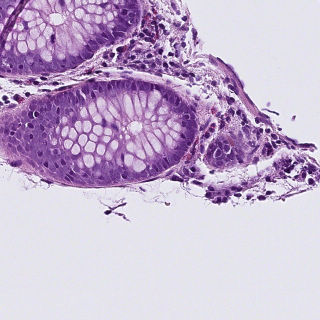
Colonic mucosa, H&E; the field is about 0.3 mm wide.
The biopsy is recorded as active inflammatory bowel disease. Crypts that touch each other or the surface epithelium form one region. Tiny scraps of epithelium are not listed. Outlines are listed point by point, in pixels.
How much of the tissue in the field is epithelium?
About 55%.
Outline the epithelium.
199,123 189,102 166,84 128,76 91,79 1,116 0,152 15,167 59,183 110,188 155,178 180,162
0,75 74,69 128,38 142,0 0,0
240,135 226,134 214,140 207,149 204,157 205,162 215,169 232,169 244,166 251,159 252,154